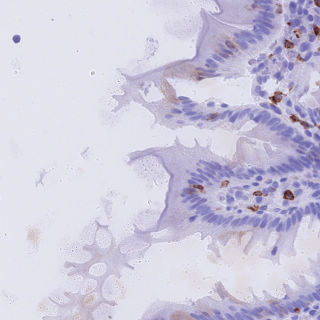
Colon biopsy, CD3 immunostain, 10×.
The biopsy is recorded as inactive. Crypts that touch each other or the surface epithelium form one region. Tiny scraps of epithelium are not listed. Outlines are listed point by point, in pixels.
Epithelium makes up about 60% of the tissue, in 3 regions, 3 cut by the border.
Epithelium:
199,0 208,7 200,12 194,54 144,73 138,81 141,86 151,82 161,91 159,100 146,105 158,123 172,130 191,125 235,132 235,150 230,157 220,156 197,140 187,146 177,139 169,146 131,153 130,166 153,159 168,176 167,189 155,223 146,229 137,227 120,244 137,249 158,232 167,232 171,242 199,233 203,239 211,238 213,251 233,242 246,254 260,241 264,257 278,263 282,253 295,253 294,242 303,222 310,227 318,222 319,232 319,201 279,214 238,214 220,205 216,194 233,182 319,172 319,145 266,109 198,102 178,95 173,82 240,76 247,60 266,47 279,30 281,0
319,86 311,95 310,98 301,105 301,108 305,118 319,128
319,254 306,274 292,279 295,287 284,283 278,296 264,291 262,297 254,293 240,298 218,282 210,295 189,304 168,304 140,319 285,319 319,303